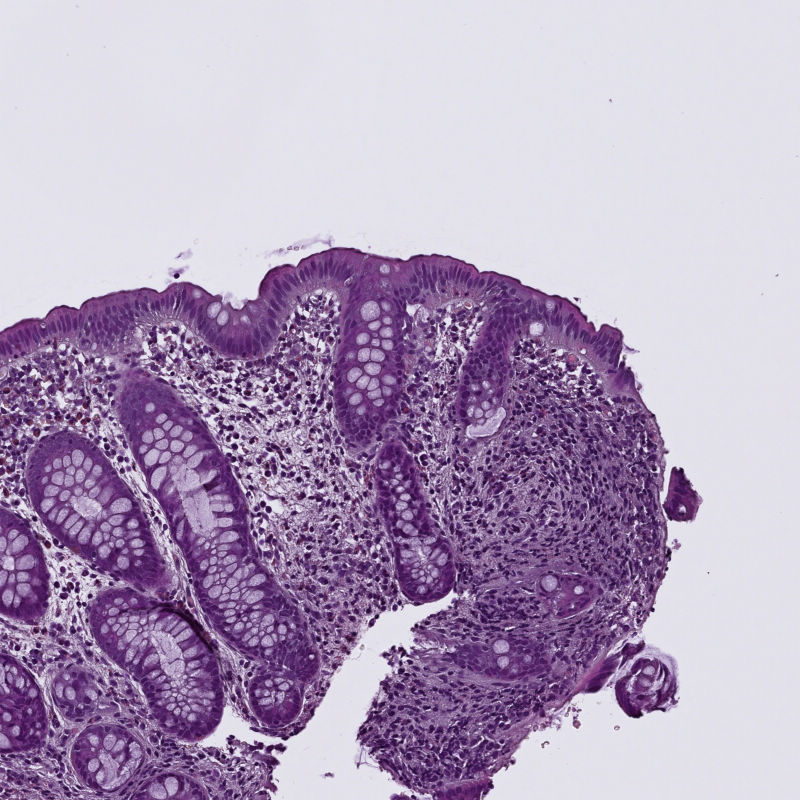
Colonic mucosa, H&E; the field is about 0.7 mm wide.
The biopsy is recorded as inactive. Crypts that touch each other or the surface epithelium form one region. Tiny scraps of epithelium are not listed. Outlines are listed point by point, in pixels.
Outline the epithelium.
(619, 330) (597, 327) (565, 298) (450, 256) (401, 259) (335, 247) (273, 268) (256, 296) (241, 306) (180, 282) (163, 290) (120, 291) (24, 319) (0, 332) (0, 372) (37, 350) (61, 346) (127, 365) (116, 410) (132, 454) (165, 514) (206, 616) (227, 642) (260, 663) (249, 701) (260, 720) (276, 727) (299, 714) (320, 656) (300, 610) (261, 561) (250, 534) (249, 508) (227, 458) (198, 414) (144, 365) (149, 330) (181, 323) (221, 354) (251, 359) (274, 345) (306, 296) (332, 294) (342, 325) (332, 374) (335, 417) (348, 441) (362, 448) (399, 413) (408, 375) (406, 336) (425, 330) (441, 306) (472, 301) (480, 311) (481, 327) (462, 369) (455, 405) (463, 449) (493, 440) (507, 426) (511, 350) (522, 340) (574, 351) (610, 391) (636, 395) (636, 377) (626, 362)
(0, 506) (0, 614) (31, 623) (49, 610) (51, 576) (28, 523)
(44, 437) (26, 473) (42, 523) (100, 571) (158, 596) (130, 588) (102, 592) (89, 609) (97, 644) (141, 686) (164, 731) (199, 741) (217, 728) (226, 704) (208, 635) (169, 600) (173, 577) (142, 506) (101, 450) (69, 431)
(388, 444) (375, 461) (372, 475) (376, 506) (393, 544) (396, 576) (409, 599) (419, 604) (435, 602) (453, 588) (455, 555) (433, 524) (411, 456) (400, 445)
(676, 469) (671, 474) (665, 510) (672, 520) (683, 523) (694, 518) (699, 508) (699, 497) (684, 471)
(550, 655) (543, 643) (515, 630) (470, 643) (435, 634) (429, 662) (439, 670) (456, 669) (484, 680) (515, 682) (546, 671)
(525, 578) (526, 584) (539, 597) (546, 610) (560, 618) (570, 617) (586, 609) (597, 593) (590, 579) (580, 574) (563, 573) (553, 565) (532, 570)
(0, 652) (2, 756) (40, 747) (47, 737) (49, 721) (45, 696) (37, 679) (19, 660)
(66, 666) (52, 680) (51, 696) (66, 718) (73, 721) (89, 717) (101, 702) (102, 694) (87, 671) (76, 666)
(89, 726) (74, 743) (72, 765) (80, 781) (91, 789) (115, 792) (139, 769) (145, 757) (145, 745) (132, 732) (117, 724)
(644, 643) (641, 642) (636, 645) (627, 643) (619, 653) (602, 657) (582, 682) (580, 691) (585, 694) (598, 692) (617, 668) (622, 667) (644, 649)
(655, 658) (639, 659) (615, 686) (618, 703) (633, 717) (656, 710) (676, 691) (675, 677) (665, 664)
(130, 799) (208, 799) (196, 779) (177, 771) (165, 771) (146, 782)
(492, 784) (488, 780) (461, 783) (439, 792) (435, 799) (484, 799) (491, 790)
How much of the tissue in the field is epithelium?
About 45%.